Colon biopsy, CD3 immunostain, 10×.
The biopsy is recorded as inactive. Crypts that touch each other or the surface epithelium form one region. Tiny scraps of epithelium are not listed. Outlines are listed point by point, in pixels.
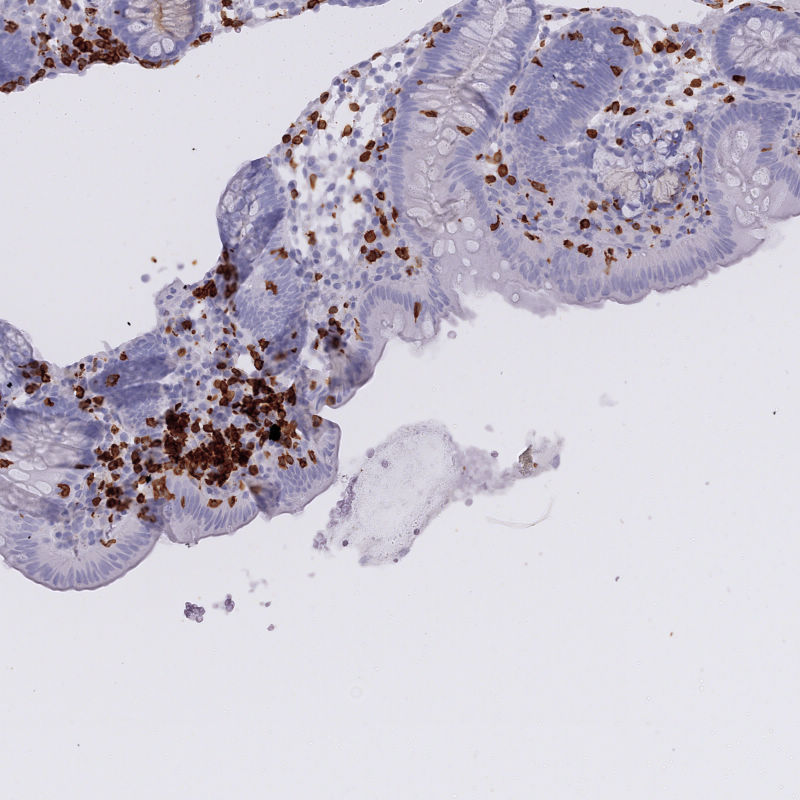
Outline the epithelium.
0,26 0,91 22,92 35,81 37,51 25,31 13,23
788,108 774,100 741,100 711,117 700,162 711,220 697,236 619,263 532,241 490,203 482,165 506,99 515,92 508,120 527,185 545,197 566,196 573,184 559,150 614,97 632,62 634,36 618,19 584,17 556,35 525,72 542,23 537,1 463,0 402,84 386,159 391,215 414,249 421,280 382,283 367,292 346,353 324,370 298,375 290,423 305,451 278,461 237,501 208,497 179,476 152,479 115,535 70,555 53,548 48,532 61,523 95,466 105,426 59,391 14,404 0,424 3,562 51,591 95,591 123,578 163,539 195,545 233,536 257,517 270,522 303,512 340,477 342,429 321,414 324,408 337,410 374,377 392,338 424,347 438,340 444,321 457,327 474,312 463,301 470,290 496,293 536,314 555,303 599,310 607,301 641,303 652,292 694,286 751,258 765,245 770,226 799,217 799,163 782,147
110,9 112,30 130,55 148,67 163,68 176,63 196,42 207,0 112,0
677,120 647,114 580,152 583,170 620,221 657,221 682,204 693,177 693,143
724,17 710,38 711,61 723,78 740,87 799,94 799,17 754,3 740,5
259,157 227,184 216,226 231,270 227,308 280,373 300,362 312,323 287,248 289,198 277,170
1,319 0,406 10,397 18,396 36,378 41,364 29,337 14,324
147,332 127,343 89,385 94,394 121,415 125,427 157,441 163,429 161,411 166,380 173,373 175,363 162,339
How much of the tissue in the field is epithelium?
About 55%.